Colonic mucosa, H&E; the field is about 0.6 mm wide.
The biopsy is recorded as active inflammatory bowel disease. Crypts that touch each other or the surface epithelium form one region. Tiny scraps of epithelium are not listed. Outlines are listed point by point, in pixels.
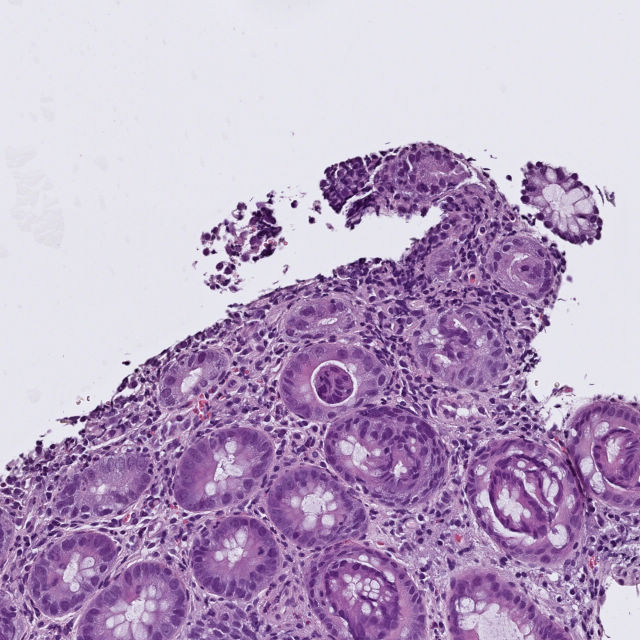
Epithelium:
(466, 173) (450, 154) (428, 144) (402, 154) (372, 180) (377, 189) (390, 198) (418, 205) (439, 199) (461, 182)
(499, 244) (487, 264) (492, 279) (525, 299) (538, 299) (550, 290) (554, 271) (539, 243) (531, 238) (516, 237)
(532, 165) (525, 174) (521, 200) (536, 210) (535, 217) (568, 243) (600, 240) (603, 221) (593, 191) (574, 173) (542, 163)
(227, 358) (214, 349) (179, 356) (165, 373) (160, 392) (162, 404) (173, 412) (190, 408) (213, 382) (225, 374) (229, 364)
(295, 355) (281, 375) (281, 396) (295, 414) (331, 425) (325, 440) (331, 467) (385, 505) (425, 505) (445, 477) (445, 455) (424, 420) (397, 407) (368, 406) (385, 385) (384, 368) (355, 346) (318, 344)
(355, 321) (346, 303) (337, 299) (314, 300) (289, 314) (285, 334) (296, 341) (310, 341) (347, 331)
(429, 316) (413, 338) (422, 367) (464, 390) (482, 388) (499, 378) (506, 366) (503, 344) (477, 309) (463, 304)
(150, 461) (140, 453) (116, 455) (73, 474) (55, 508) (68, 518) (101, 518) (129, 507) (150, 484)
(267, 436) (240, 426) (199, 441) (179, 465) (174, 483) (177, 501) (198, 513) (244, 500) (271, 466) (274, 448)
(269, 494) (271, 519) (284, 536) (311, 549) (337, 545) (368, 531) (367, 514) (360, 500) (314, 466) (289, 470)
(638, 412) (618, 402) (590, 404) (575, 414) (557, 450) (520, 438) (490, 442) (466, 473) (479, 526) (508, 555) (551, 566) (571, 552) (589, 501) (639, 508)
(1, 601) (0, 602) (0, 639) (14, 639) (16, 637) (18, 629) (17, 613) (9, 602)
(110, 538) (94, 531) (76, 532) (42, 554) (34, 565) (29, 590) (43, 612) (62, 616) (96, 590) (117, 560)
(186, 590) (161, 563) (133, 565) (91, 603) (78, 624) (77, 639) (171, 639) (187, 614)
(241, 516) (205, 531) (194, 541) (190, 557) (193, 573) (205, 589) (244, 603) (276, 576) (281, 556) (269, 530)
(305, 576) (309, 604) (334, 639) (426, 639) (423, 593) (387, 554) (369, 546) (343, 548)
(452, 582) (447, 603) (452, 639) (481, 639) (478, 627) (469, 626) (468, 620) (492, 608) (512, 622) (524, 639) (572, 639) (527, 596) (490, 570) (473, 568)
Epithelium makes up about 45% of the tissue, in 17 regions, 5 cut by the border.